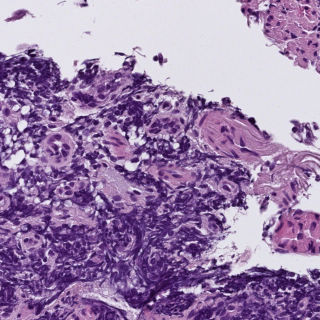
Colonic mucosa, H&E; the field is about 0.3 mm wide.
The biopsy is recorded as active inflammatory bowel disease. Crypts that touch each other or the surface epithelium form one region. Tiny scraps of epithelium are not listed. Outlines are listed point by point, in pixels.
There is no epithelium in this field.